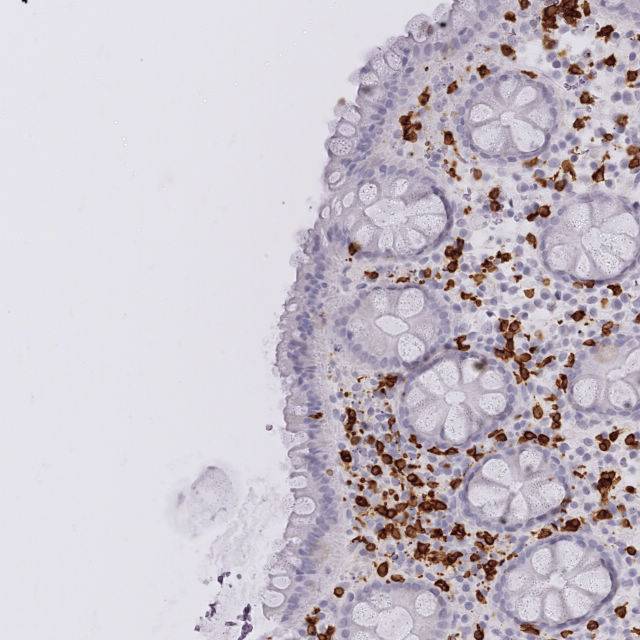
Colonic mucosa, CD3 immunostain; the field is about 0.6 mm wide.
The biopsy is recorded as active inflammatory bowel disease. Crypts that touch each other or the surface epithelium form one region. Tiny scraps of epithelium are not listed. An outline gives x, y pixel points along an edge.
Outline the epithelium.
508,0 451,0 430,15 416,14 402,34 367,54 353,74 354,100 338,103 323,144 325,197 290,257 295,279 277,324 273,364 284,395 290,510 257,593 264,621 276,625 255,639 313,639 303,634 303,619 333,571 328,561 342,531 343,499 327,396 329,344 363,370 402,374 397,420 423,449 463,452 515,414 514,375 499,359 455,343 450,308 432,286 382,281 350,296 335,288 345,261 417,263 449,241 456,208 448,191 425,168 390,153 387,138 433,66 456,60 484,37
531,72 506,69 487,75 451,114 463,149 486,166 506,168 546,158 564,125 557,90
586,0 611,20 639,25 639,0
596,186 569,192 551,215 537,220 541,265 554,280 577,288 615,285 639,268 639,204
639,334 598,337 577,352 563,378 567,399 577,412 600,419 634,419 639,415
562,458 535,440 492,450 464,480 458,495 462,516 496,535 528,533 556,520 574,499
453,613 442,592 422,579 375,579 348,595 336,626 340,639 446,639
607,546 580,532 558,533 526,545 501,571 491,602 506,622 524,633 558,634 581,627 608,607 621,587
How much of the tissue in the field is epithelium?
About 50%.